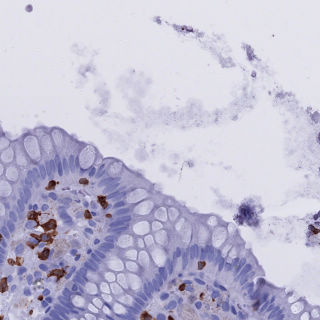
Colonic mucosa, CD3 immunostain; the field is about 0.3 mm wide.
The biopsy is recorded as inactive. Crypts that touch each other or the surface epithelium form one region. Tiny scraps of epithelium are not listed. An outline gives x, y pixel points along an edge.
Epithelium:
0,119 0,297 29,207 42,191 72,185 94,194 101,240 41,319 141,319 172,278 190,273 220,282 253,319 319,319 319,304 269,280 221,215 193,209 61,126 14,136
Epithelium makes up about 55% of the tissue, in 1 region, 1 cut by the border.